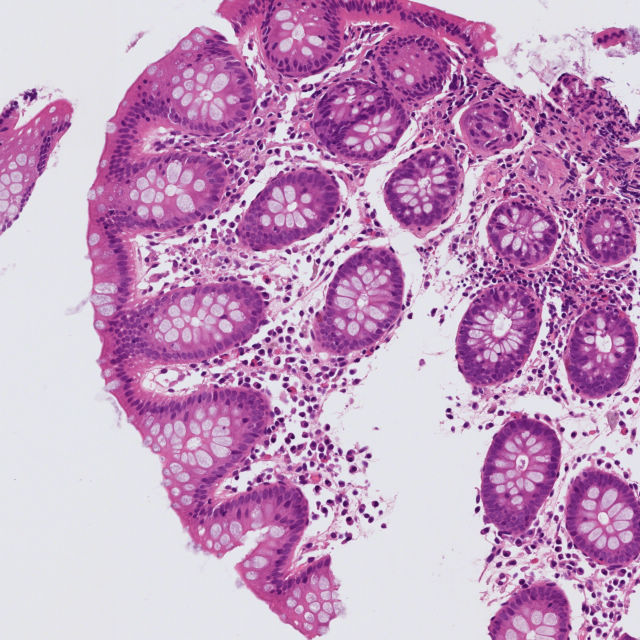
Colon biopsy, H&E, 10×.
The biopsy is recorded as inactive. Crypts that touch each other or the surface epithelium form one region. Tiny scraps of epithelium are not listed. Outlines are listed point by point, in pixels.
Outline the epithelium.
63,100 52,102 21,125 16,105 7,105 0,115 0,235 20,217 55,146 71,125 73,111
197,26 143,72 106,133 86,233 93,327 102,345 98,362 142,442 160,457 170,504 195,544 221,556 259,530 259,540 236,566 240,577 284,622 313,637 336,617 338,586 328,557 292,567 310,520 302,491 275,483 229,498 217,494 265,434 267,399 237,387 165,395 145,386 156,367 198,363 248,341 266,315 261,295 239,282 139,296 135,238 204,219 227,184 219,161 185,151 147,153 146,142 159,129 223,135 250,118 258,98 238,45 216,29
217,11 240,43 255,31 266,64 292,79 328,69 345,47 349,25 392,27 363,78 334,84 314,112 321,145 355,163 379,161 396,147 410,110 443,90 453,45 479,69 498,52 489,24 407,0 225,0
464,113 460,129 470,148 493,155 515,145 519,137 518,125 499,103 483,101 473,104
597,42 602,46 613,47 617,45 623,45 630,40 630,34 626,30 609,28 598,36
336,182 316,169 276,176 250,204 239,225 242,244 254,252 278,250 320,232 339,209 341,195
386,249 369,247 339,268 314,323 311,338 320,351 336,356 360,351 380,342 394,326 404,305 405,275 398,259
444,150 412,155 385,184 384,198 390,212 412,233 430,231 456,207 464,178 455,159
501,204 487,223 488,239 493,249 527,268 547,260 560,232 554,216 545,208 524,200
604,207 588,216 582,228 582,240 594,260 610,265 631,255 636,245 636,230 621,211
524,289 493,286 464,315 456,336 456,356 468,382 480,387 504,383 530,356 542,313
614,307 592,309 577,321 564,359 570,382 592,399 620,388 637,356 636,330
525,417 509,421 494,437 482,470 485,512 494,525 513,534 523,532 535,519 562,463 556,433
589,468 572,483 566,529 588,557 620,567 639,555 639,501 616,475
567,597 552,583 514,592 492,619 490,638 569,639 572,611
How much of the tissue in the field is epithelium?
About 50%.